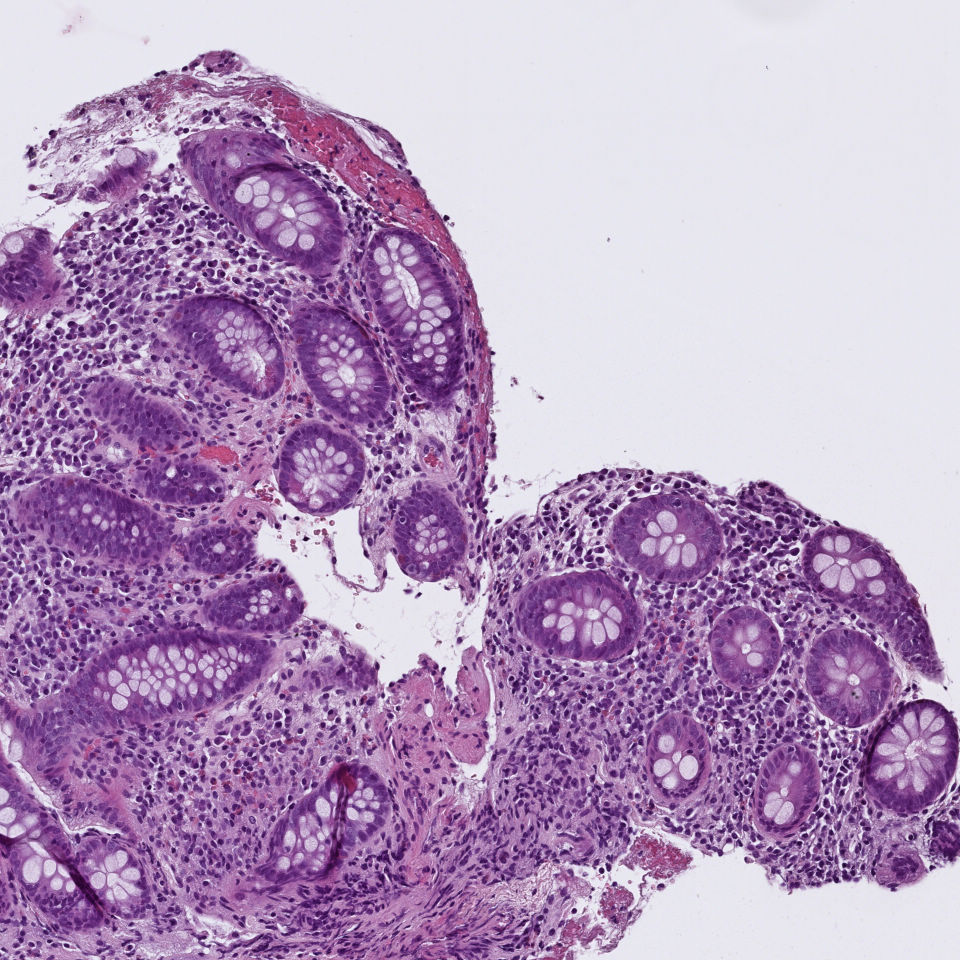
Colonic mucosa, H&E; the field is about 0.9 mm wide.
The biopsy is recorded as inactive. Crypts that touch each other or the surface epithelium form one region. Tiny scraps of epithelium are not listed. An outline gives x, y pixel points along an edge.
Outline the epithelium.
43,227 27,226 8,233 0,242 0,307 9,312 44,311 61,298 63,274 54,262 50,234
83,183 76,181 74,178 71,181 65,183 61,182 55,185 51,194 41,193 40,195 47,199 53,199 57,204 68,202 78,189 82,187
154,154 136,148 124,152 87,184 80,198 93,205 120,202 141,184 156,159
181,143 181,165 200,195 266,250 311,274 336,266 346,242 342,216 314,181 284,161 282,140 223,128
387,227 373,237 363,263 375,313 436,415 449,415 466,350 459,301 429,243 409,229
92,390 88,401 96,415 141,450 169,453 189,434 172,407 140,394 124,379 108,374
173,312 168,332 178,347 227,386 262,401 281,389 286,355 273,327 248,301 202,295
302,303 293,314 291,329 311,391 343,420 357,426 374,421 384,412 392,390 374,342 349,312 320,302
16,504 18,518 30,529 85,557 134,567 175,553 199,572 227,576 247,565 257,549 250,531 238,524 187,531 142,503 80,477 47,479
134,480 148,497 186,506 214,503 226,490 225,480 212,466 182,458 156,460 142,468
302,423 282,443 279,491 302,513 328,516 346,507 361,488 366,458 350,437 317,422
419,481 400,502 392,538 403,572 418,581 434,582 448,577 464,560 468,528 443,489
617,516 611,532 615,548 629,565 657,581 683,582 709,571 724,545 715,516 687,496 652,495
294,578 269,574 210,595 202,618 231,634 201,629 133,639 38,705 22,707 0,695 0,920 12,902 2,853 30,901 64,932 83,935 109,918 145,916 153,894 128,846 137,837 132,815 112,781 88,785 73,776 75,740 216,708 250,691 276,656 266,641 242,633 284,633 306,604; excluding 11,757 16,758 16,761 33,778 41,791 50,799 52,804 70,825 74,827 97,825 108,829 117,830 128,839 128,842 123,843 115,837 111,838 97,837 89,841 86,841 76,850 74,850 60,823 47,812 42,803 30,791 18,775 16,768 10,760
519,597 515,618 522,633 565,659 593,662 619,655 636,641 643,626 635,599 601,571 547,577
745,607 729,612 716,624 710,649 726,682 753,688 774,672 782,645 771,619 755,608
820,530 802,557 804,575 813,588 876,624 911,670 937,680 942,666 914,590 893,559 856,530
834,629 811,648 806,686 824,715 855,728 882,711 894,689 894,672 870,638 855,630
381,776 358,763 333,769 275,826 254,864 255,877 289,886 337,876 390,816 392,800
378,674 363,655 344,653 326,657 312,665 303,674 301,685 307,691 341,688 354,693 372,685
673,714 661,720 650,736 646,769 654,793 668,803 678,804 691,798 705,782 711,767 711,748 697,722
800,747 777,751 763,764 754,800 756,821 764,832 776,838 795,830 821,794 817,762
929,699 896,708 872,732 864,754 862,776 871,795 900,815 930,805 957,768 956,721 943,705
927,870 915,852 910,849 901,850 877,870 876,879 880,886 896,892 900,886 917,881
936,820 932,824 929,853 944,863 953,861 959,853 957,828 948,821
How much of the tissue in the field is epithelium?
About 35%.